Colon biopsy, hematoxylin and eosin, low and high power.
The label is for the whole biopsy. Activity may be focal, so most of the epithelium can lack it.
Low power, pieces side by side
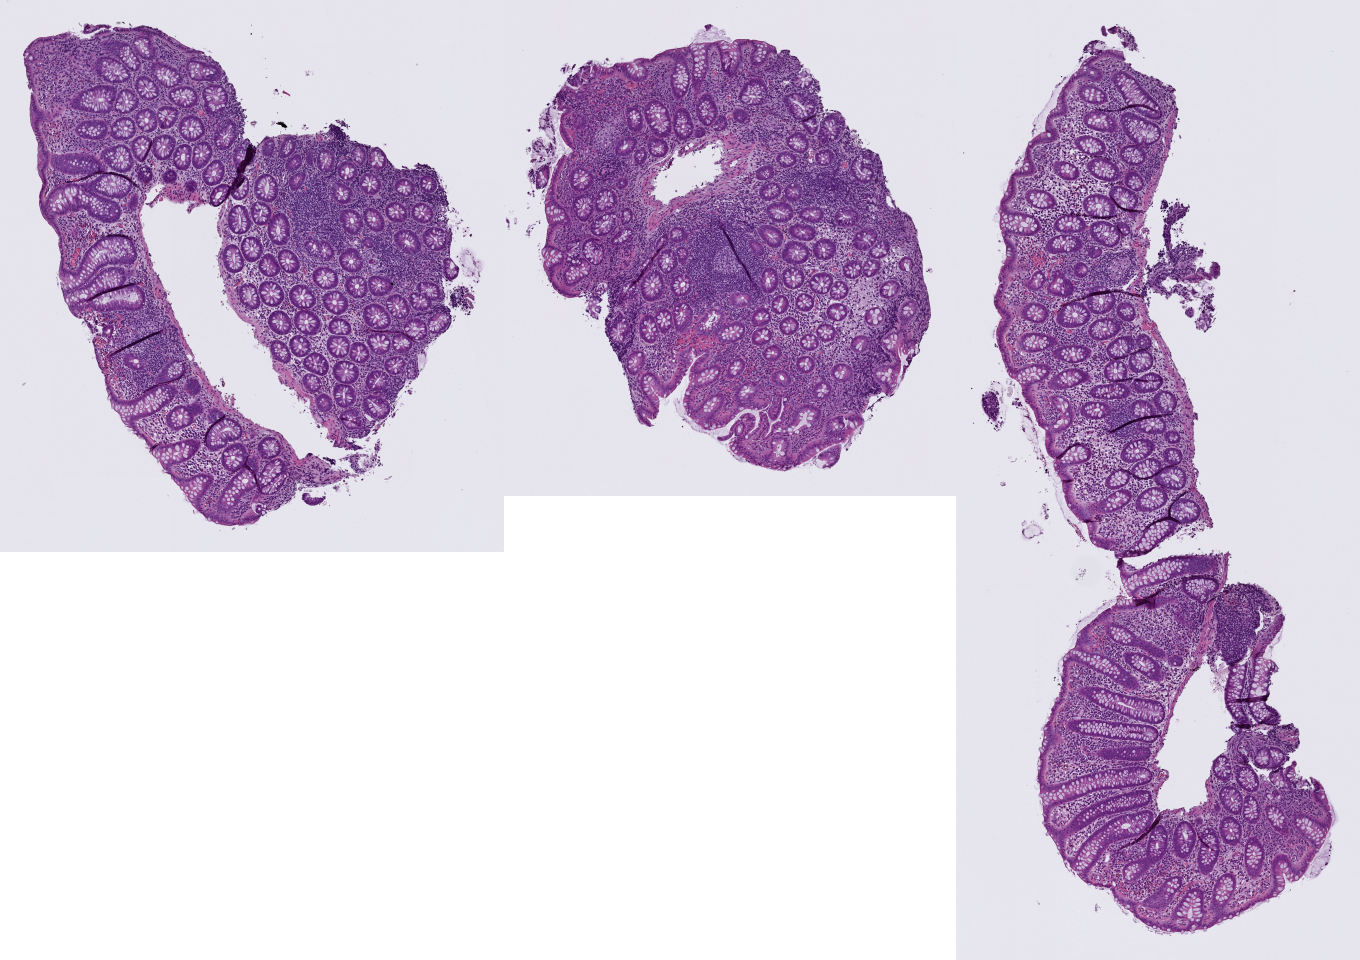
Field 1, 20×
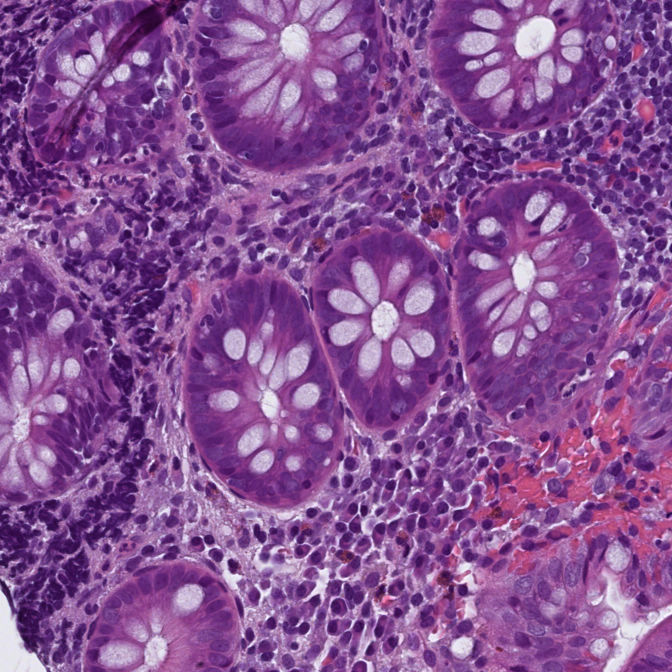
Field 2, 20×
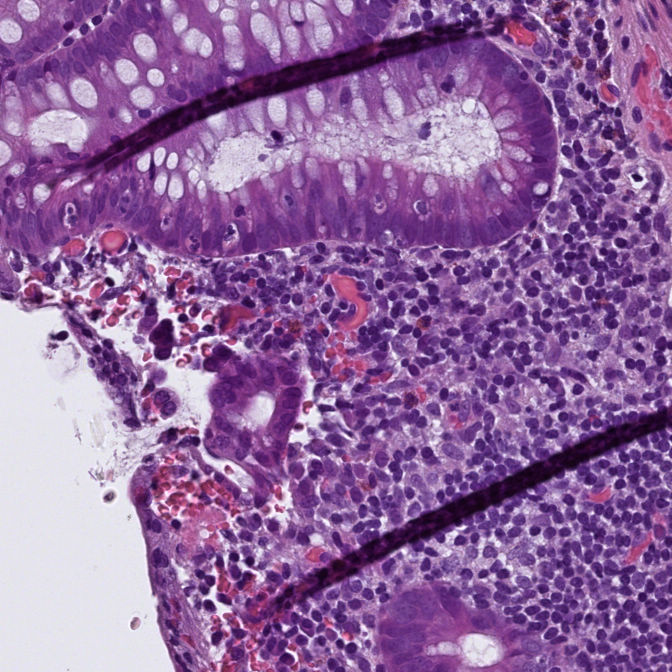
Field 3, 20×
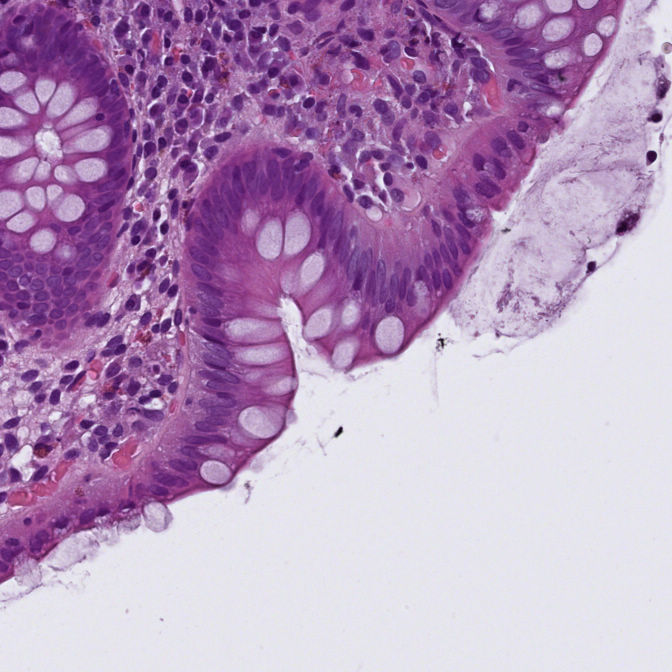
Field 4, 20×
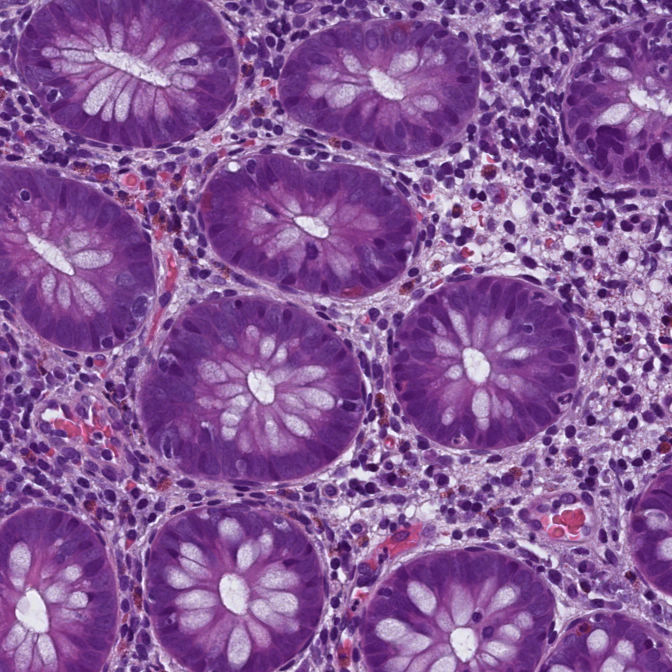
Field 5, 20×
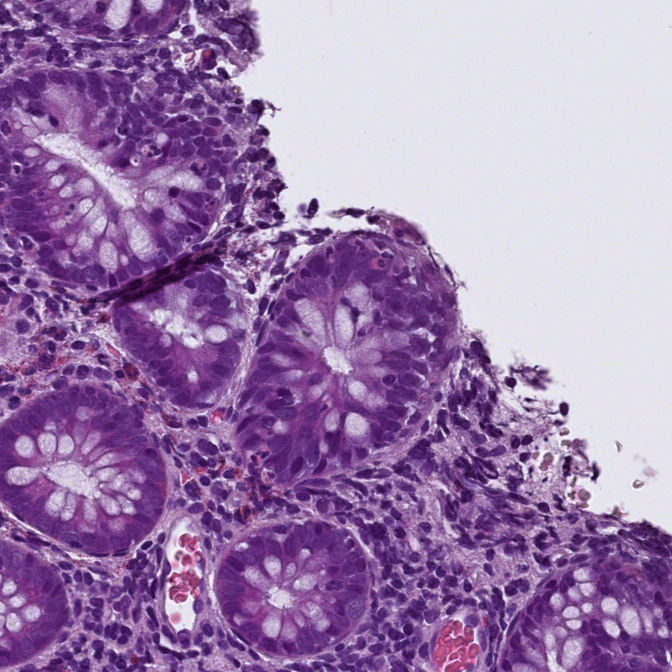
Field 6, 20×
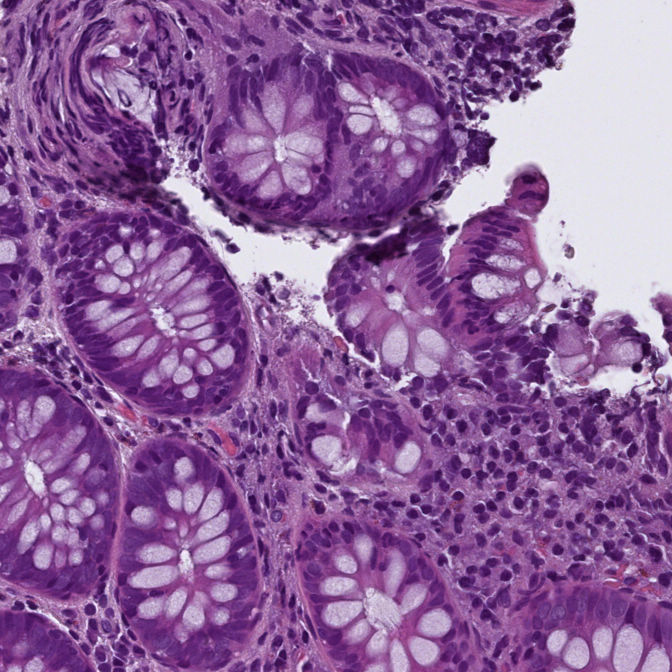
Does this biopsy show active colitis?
Colonic mucosa with active inflammation (intraepithelial neutrophils), in inflammatory bowel disease.